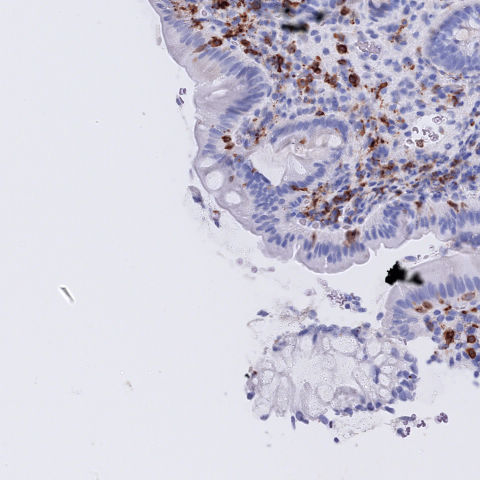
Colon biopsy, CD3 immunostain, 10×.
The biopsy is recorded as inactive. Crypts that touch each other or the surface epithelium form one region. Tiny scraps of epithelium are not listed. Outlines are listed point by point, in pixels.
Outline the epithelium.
149,0 167,52 194,82 197,149 191,167 218,208 261,237 265,257 284,263 294,259 315,273 337,273 367,262 369,251 376,254 381,245 396,249 428,233 443,243 437,258 398,279 378,330 313,323 278,334 244,376 253,411 263,421 272,412 281,417 289,412 294,427 316,421 336,430 343,423 337,416 394,413 398,401 414,401 421,378 407,344 433,332 435,307 479,298 479,205 437,207 396,200 344,233 292,225 283,212 287,200 323,181 351,153 349,126 333,116 316,116 276,128 268,143 282,158 284,171 274,184 232,142 242,120 270,93 264,71 192,22 185,5 208,0; excluding 291,374 298,357 305,357 308,359 317,357 318,360 313,364 313,367 318,366 321,372 326,372 328,375 320,376 319,382 315,384 302,380 298,385 296,385 293,382
243,0 254,8 284,12 318,20 330,16 335,11 356,5 361,0
369,11 375,18 385,18 396,8 399,0 369,0
479,2 453,10 430,31 426,40 430,60 461,78 479,73
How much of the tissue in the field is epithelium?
About 50%.